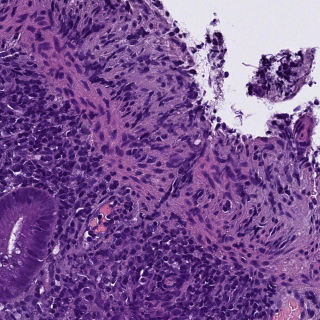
Colon biopsy, H&E, 10×.
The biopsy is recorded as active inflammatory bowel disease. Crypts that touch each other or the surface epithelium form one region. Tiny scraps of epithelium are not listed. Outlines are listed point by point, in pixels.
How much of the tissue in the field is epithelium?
About 5%.
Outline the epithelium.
43,191 20,189 0,201 0,302 24,293 44,265 56,207